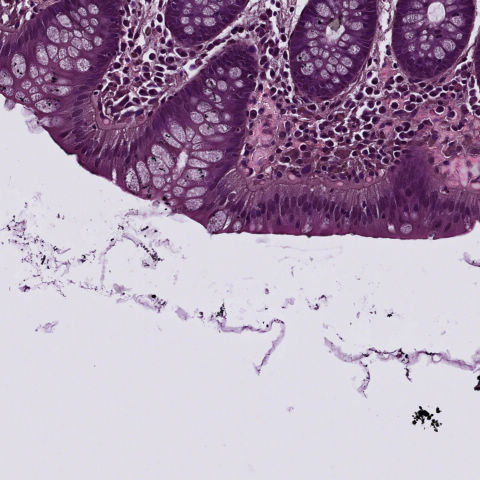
Colon biopsy, H&E, 10×.
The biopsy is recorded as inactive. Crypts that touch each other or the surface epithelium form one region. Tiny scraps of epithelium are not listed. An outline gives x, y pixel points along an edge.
Epithelium makes up about 55% of the tissue, in 4 regions, 4 cut by the border.
Epithelium:
(0, 26) (6, 99) (29, 110) (89, 172) (212, 233) (412, 241) (461, 236) (479, 225) (479, 186) (447, 185) (418, 145) (366, 182) (252, 180) (240, 166) (259, 71) (247, 42) (215, 55) (148, 121) (128, 126) (105, 119) (95, 104) (119, 50) (126, 0) (61, 0) (20, 27)
(165, 23) (179, 43) (193, 47) (209, 41) (243, 14) (251, 0) (169, 0) (165, 9)
(378, 0) (309, 0) (289, 42) (292, 80) (308, 98) (331, 99) (358, 78) (377, 35)
(474, 0) (398, 0) (392, 47) (408, 76) (430, 81) (456, 64) (474, 27)